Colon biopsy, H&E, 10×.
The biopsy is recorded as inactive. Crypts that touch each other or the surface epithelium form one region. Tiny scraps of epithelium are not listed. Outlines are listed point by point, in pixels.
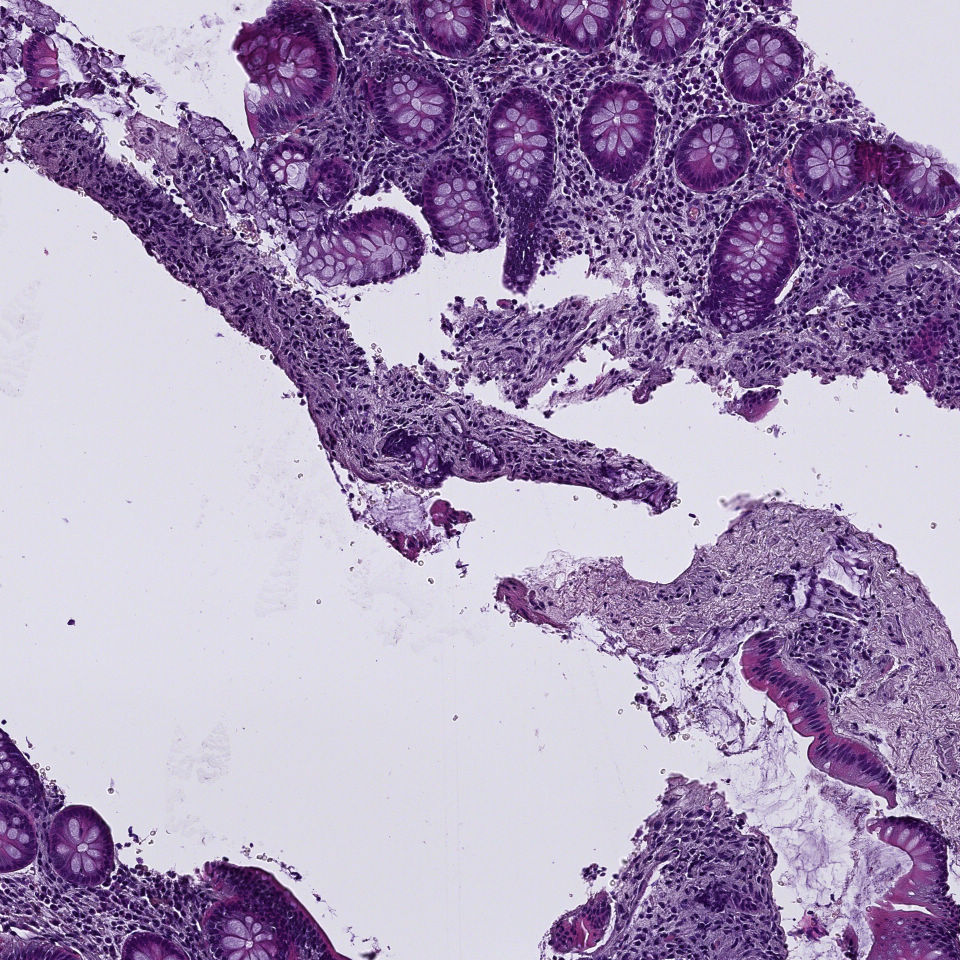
Epithelium:
0,0 0,81 9,67 21,64 24,78 15,92 24,108 67,97 92,99 120,86 104,48 86,47 60,33 66,19 50,5 19,0 7,7
187,116 222,195 270,236 293,243 302,277 355,288 393,281 419,267 426,244 403,213 378,207 345,221 327,218 352,186 345,163 324,159 292,138 268,151 245,148 216,116
312,0 274,0 265,16 242,30 235,43 238,58 259,91 255,99 244,96 249,131 258,143 289,131 334,91 336,67 328,27
385,59 367,80 364,97 387,135 402,146 425,150 436,145 450,132 456,104 451,89 443,78 422,65
411,0 414,21 433,50 461,58 477,48 486,26 483,0
529,88 509,91 487,124 488,160 512,219 504,271 520,287 531,281 537,265 538,220 554,187 557,139 546,100
506,0 524,29 584,52 600,49 607,42 623,0
628,82 609,83 600,89 582,114 579,126 585,155 598,173 613,183 640,173 655,141 654,103 640,87
642,0 633,23 635,42 641,53 659,63 684,53 705,21 705,0
729,117 700,120 679,143 676,170 692,189 708,192 722,188 747,167 752,153 748,136
780,27 753,28 731,49 723,67 723,82 738,100 756,105 771,103 797,82 804,56 794,37
791,159 799,184 826,202 838,203 854,195 873,172 892,198 912,213 935,218 959,205 956,179 940,163 928,162 914,145 901,140 870,144 841,125 826,124 804,136
434,163 421,183 422,210 434,239 456,254 494,248 499,229 478,175 456,157
770,197 747,203 733,216 710,261 709,292 700,309 715,329 732,337 766,325 800,256 791,211
948,320 934,317 917,329 908,348 908,355 917,364 922,366 932,364 948,344 954,331 952,323
383,441 380,447 382,454 404,466 411,479 422,489 439,486 452,470 447,449 438,434 398,431
463,440 460,448 461,452 477,472 491,471 495,473 504,465 504,458 498,450 483,447 469,437
780,394 774,387 767,387 759,391 744,391 740,396 735,395 727,403 727,410 740,415 747,421 755,422 774,408
754,634 742,649 742,673 750,686 763,692 786,714 799,735 810,740 807,755 811,763 895,807 897,781 883,760 868,746 835,729 829,717 826,693 815,681 785,664 784,642 776,632 761,630
0,736 0,792 25,804 39,798 43,788 37,773 10,736
0,800 0,874 21,870 34,860 38,837 24,812
74,805 54,820 48,855 56,871 72,884 94,886 114,868 115,846 105,821 94,810
206,867 211,886 221,895 204,921 216,959 351,959 334,948 300,901 267,871 222,861
605,892 570,911 551,931 551,945 561,953 583,951 603,939 614,916 614,904
874,819 869,829 901,850 911,868 870,912 866,959 959,959 959,905 950,893 944,838 918,818
0,934 0,959 81,959 66,948
122,954 122,959 188,959 180,947 154,933 139,933 132,937
Epithelium makes up about 30% of the tissue, in 27 regions, 12 cut by the border.